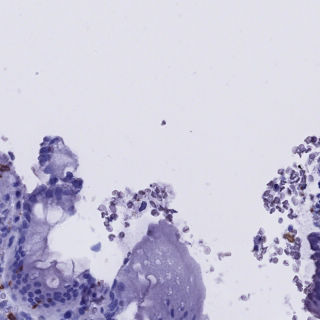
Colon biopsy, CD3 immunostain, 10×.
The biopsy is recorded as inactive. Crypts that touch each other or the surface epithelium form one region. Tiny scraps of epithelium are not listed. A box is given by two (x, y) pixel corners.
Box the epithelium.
(0, 137)-(208, 319)
(302, 231)-(319, 319)
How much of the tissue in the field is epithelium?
About 55%.